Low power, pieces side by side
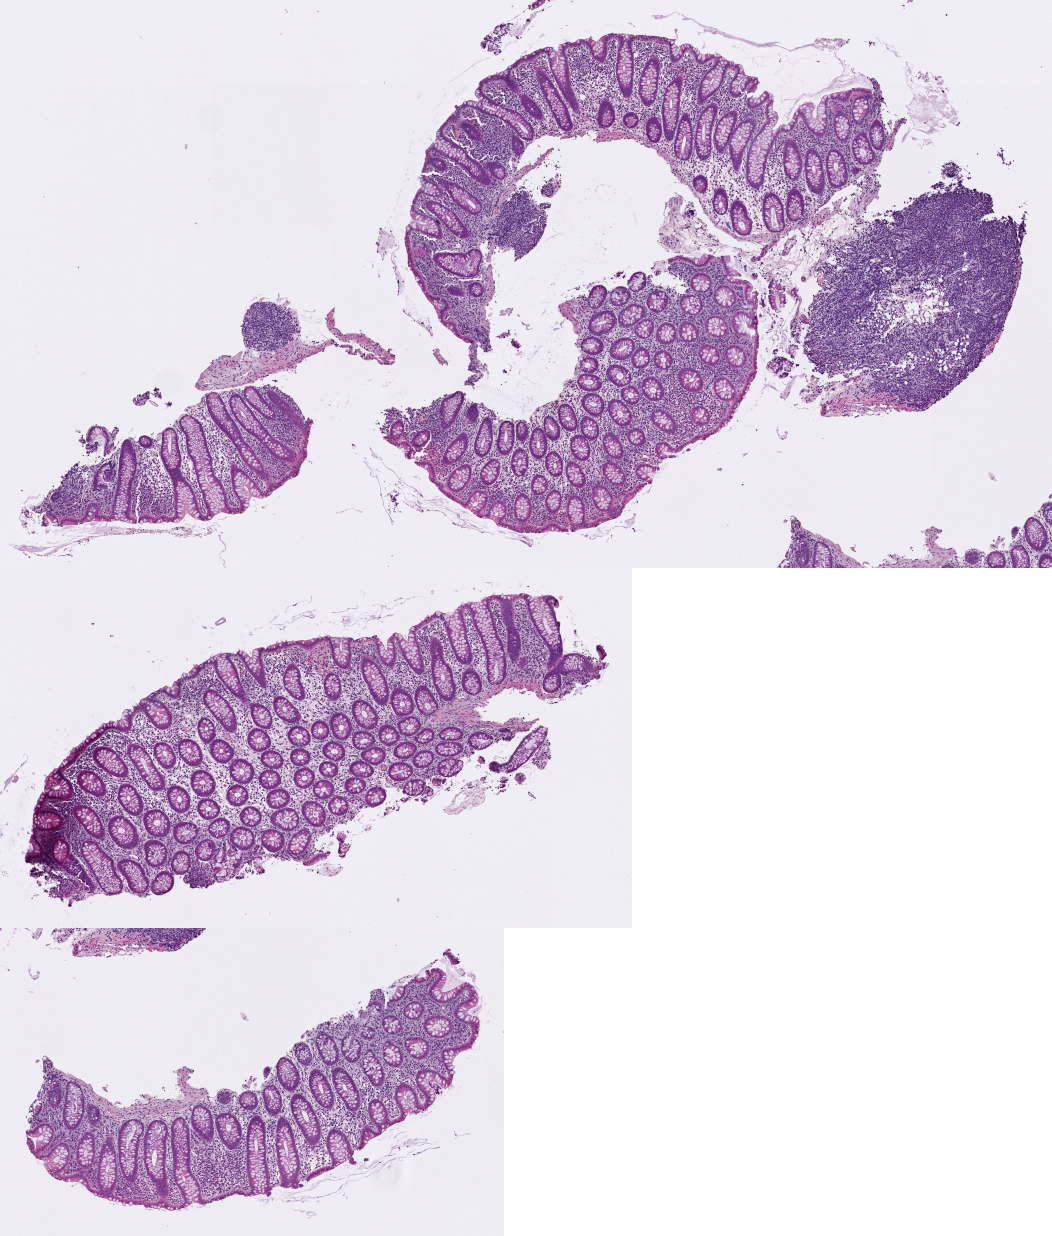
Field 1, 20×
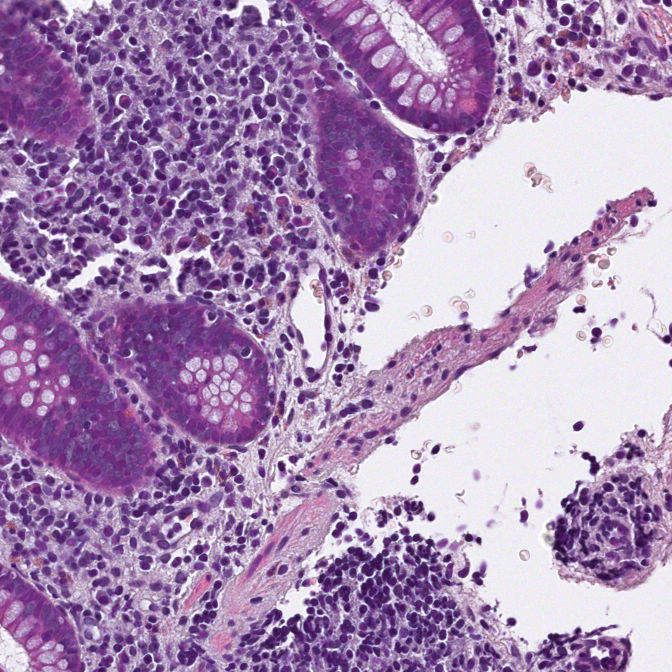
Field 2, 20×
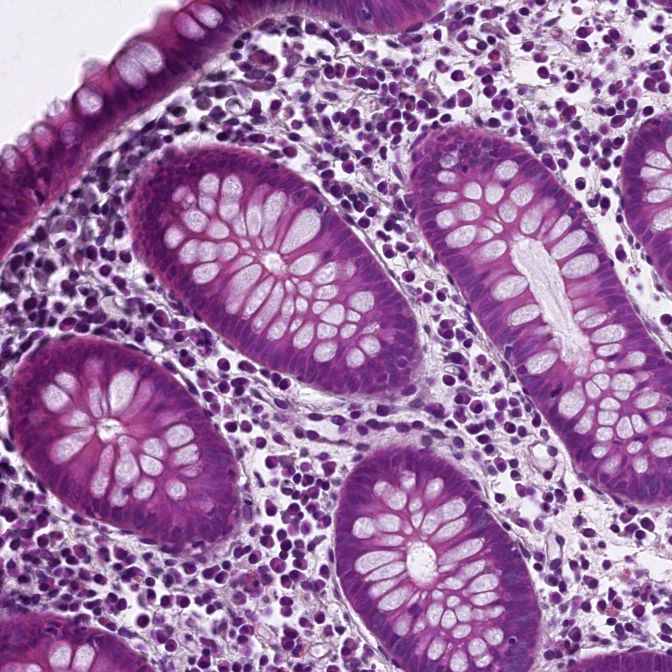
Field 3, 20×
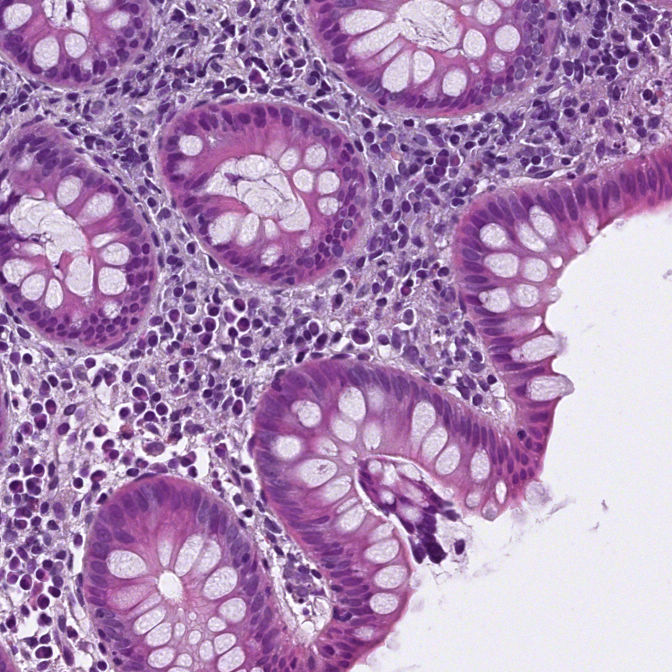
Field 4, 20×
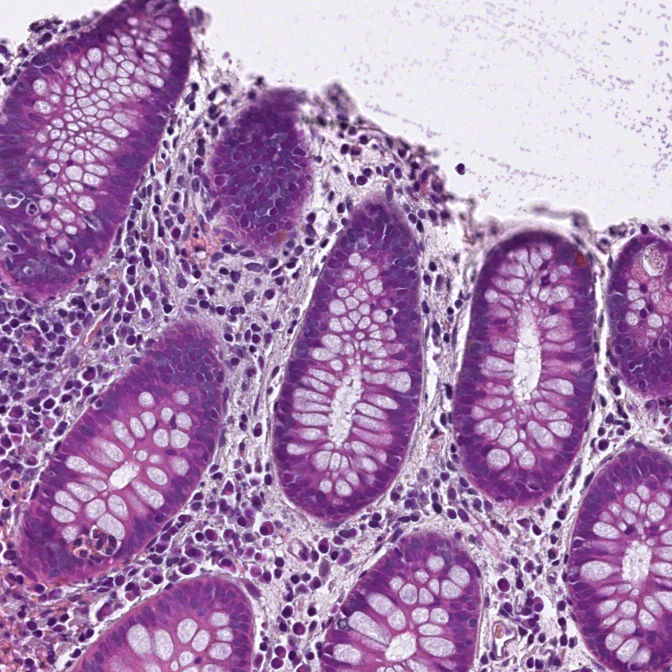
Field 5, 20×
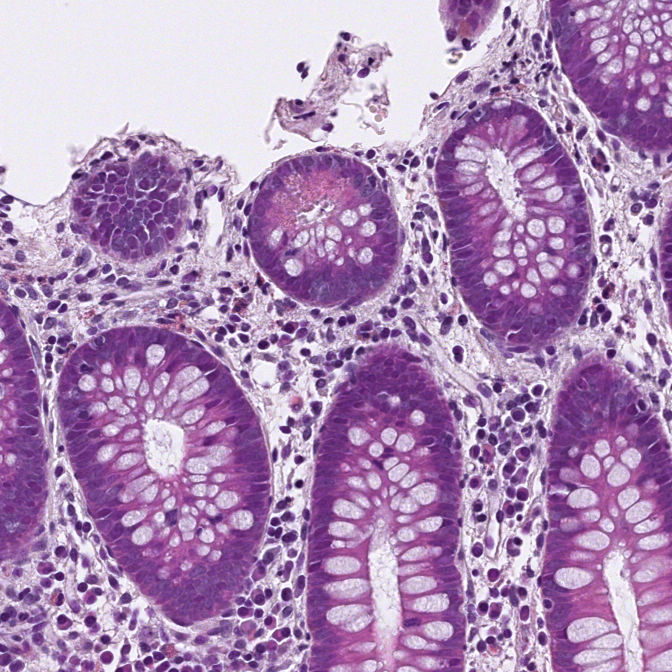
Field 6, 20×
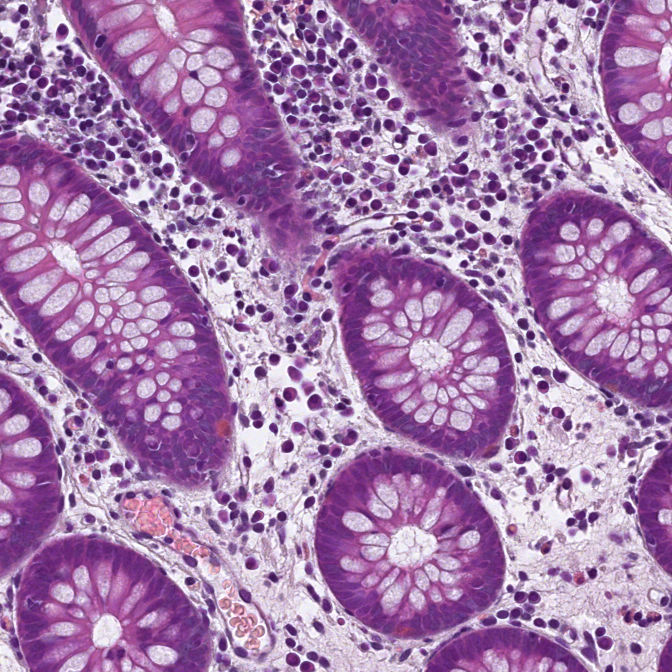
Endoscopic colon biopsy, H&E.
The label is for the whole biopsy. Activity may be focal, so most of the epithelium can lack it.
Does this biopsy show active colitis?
Active colitis: neutrophils are present within the epithelium.